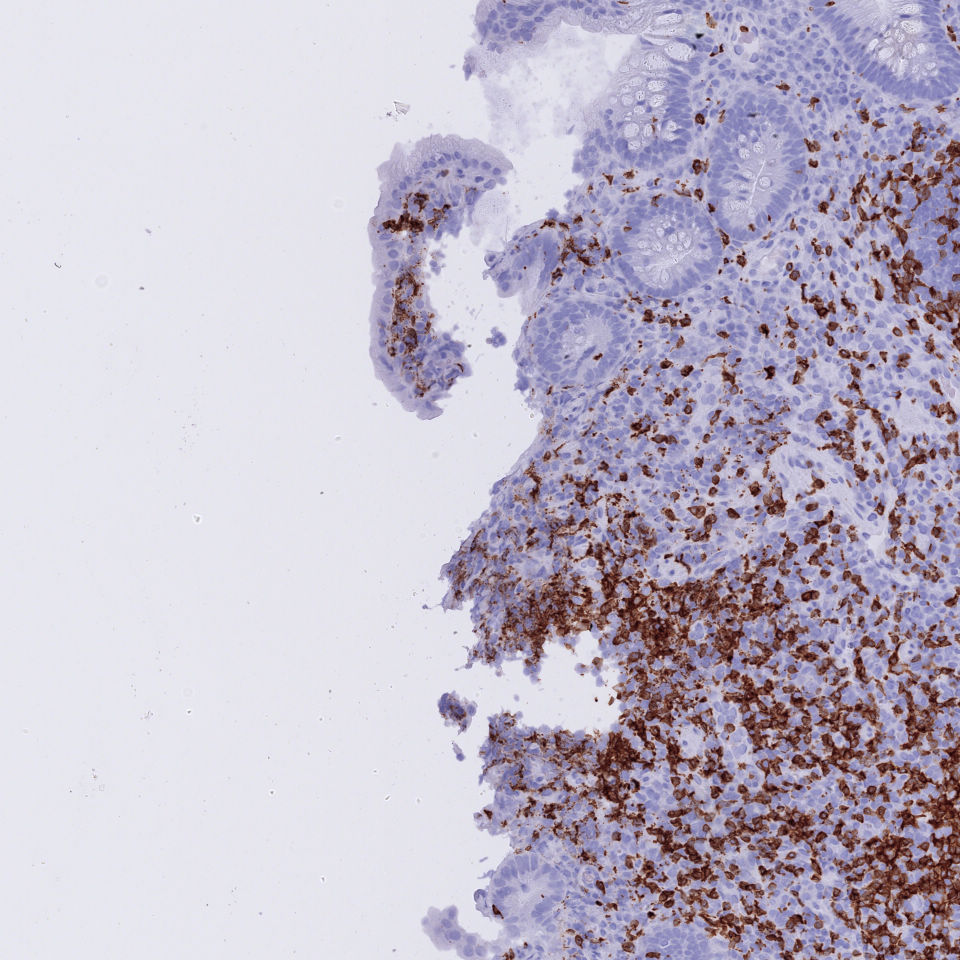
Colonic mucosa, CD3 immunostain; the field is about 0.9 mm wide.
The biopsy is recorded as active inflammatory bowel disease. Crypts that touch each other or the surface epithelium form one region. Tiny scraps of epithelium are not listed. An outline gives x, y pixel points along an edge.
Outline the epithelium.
478,3 473,16 478,38 461,66 468,76 509,67 546,45 563,26 579,26 593,35 634,36 608,90 583,115 577,175 592,177 611,157 636,170 657,172 689,153 696,127 695,93 716,45 706,0
762,89 740,92 706,145 706,205 725,233 745,242 774,228 811,177 804,130 785,100
802,0 855,74 886,95 934,103 959,92 946,0
457,134 432,134 420,140 409,153 398,150 377,172 378,201 367,226 375,287 369,314 368,353 388,391 421,420 439,417 442,408 397,370 389,346 396,287 406,251 397,233 398,219 411,194 436,174 448,170 463,172 489,192 507,183 513,165 496,147
549,233 544,232 525,239 513,253 496,283 502,298 518,296 520,311 530,313 538,307 551,290 562,264 560,245
628,196 610,223 609,261 629,286 651,300 669,301 716,275 726,248 690,197
624,313 601,300 580,296 538,315 528,330 529,355 538,376 561,390 591,387 606,380 620,365 631,340
565,875 536,852 518,852 473,893 475,909 502,927 495,939 486,942 459,925 454,905 443,910 430,907 421,920 422,929 440,951 455,950 462,959 494,959 515,950 526,934 558,930 556,910 566,894
639,945 643,959 728,959 719,940 691,922 659,924
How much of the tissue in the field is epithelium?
About 20%.